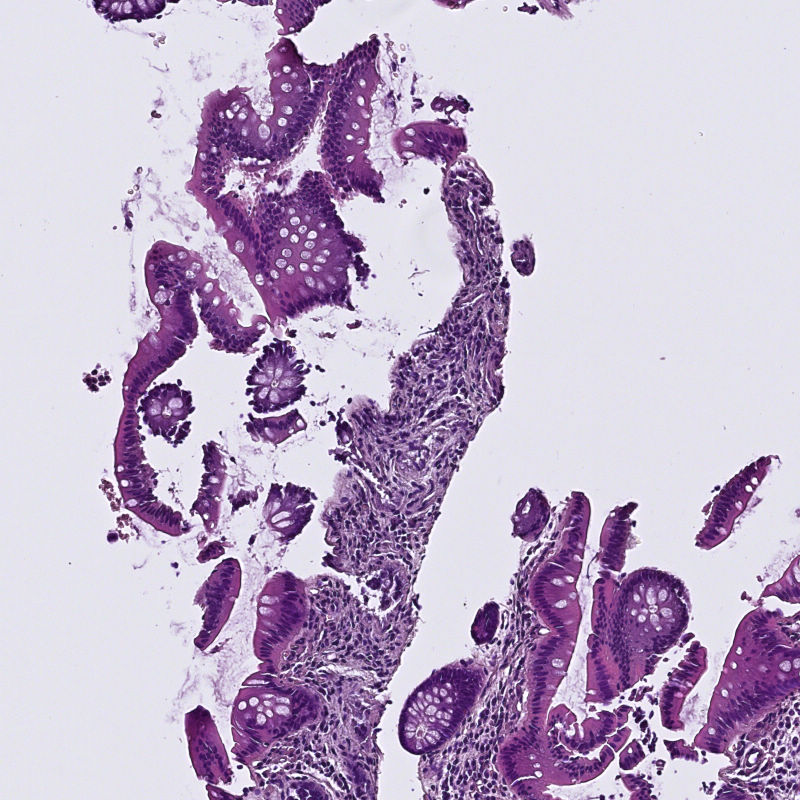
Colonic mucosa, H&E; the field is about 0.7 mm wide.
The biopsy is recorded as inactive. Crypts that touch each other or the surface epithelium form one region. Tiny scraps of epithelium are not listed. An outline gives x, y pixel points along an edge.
Epithelium:
93,3 106,18 121,22 151,19 161,13 168,3 180,0 93,0
330,0 218,0 254,7 273,5 282,26 281,40 269,55 271,112 263,115 237,86 215,92 203,108 194,167 186,184 246,271 265,313 254,315 248,326 242,325 240,309 220,281 209,275 210,268 198,253 160,241 147,254 145,283 159,323 138,344 124,375 114,474 125,507 173,537 188,533 193,526 154,494 153,472 146,462 140,430 146,425 174,447 190,431 187,417 193,402 189,394 175,384 146,389 185,353 197,335 199,324 191,297 198,298 197,309 213,336 212,347 243,355 267,328 286,325 289,319 315,308 348,307 352,288 348,270 353,269 359,281 370,274 360,255 362,247 344,229 332,188 320,172 307,172 290,193 262,194 250,210 235,192 221,192 233,161 252,159 268,170 286,162 313,128 331,91 319,146 321,163 339,186 363,193 378,204 384,202 385,179 369,157 375,95 382,82 377,43 366,42 344,59 323,66 308,64 289,37 300,33
393,137 393,146 399,155 411,159 424,158 446,166 456,162 468,146 462,129 432,120 414,122 400,129
282,341 272,343 263,350 247,377 252,404 262,414 294,404 306,390 303,381 308,370 296,357 296,351
213,443 203,448 201,462 204,472 201,476 201,487 198,497 190,509 190,513 198,515 202,524 207,528 212,527 218,519 222,492 227,477 223,455
258,491 241,490 236,494 231,494 228,497 231,502 231,510 233,512 238,511 240,508 257,501 259,497
305,422 297,410 292,410 281,416 253,419 246,426 246,431 255,442 275,445 303,430
273,483 262,507 262,515 275,538 287,543 299,535 309,522 314,510 312,497 303,487
582,492 567,500 561,543 531,584 531,602 545,633 528,662 525,715 499,755 507,784 522,799 562,799 545,792 550,784 591,781 614,759 615,751 623,770 645,757 637,740 627,742 631,731 623,723 629,706 602,710 598,719 587,717 579,726 564,704 551,705 567,674 583,616 579,580 592,510
534,490 519,502 512,516 513,531 527,541 540,534 550,517 550,508 546,499 541,493
632,503 616,507 600,533 598,577 592,588 592,632 587,639 585,703 606,704 650,672 677,642 690,618 685,588 668,573 644,568 622,584 618,582 631,542
770,459 763,457 749,465 714,499 710,516 696,537 698,546 709,550 725,541 749,505 760,501 755,493 771,470
289,571 277,573 256,600 253,654 259,662 233,703 233,757 207,710 199,707 186,717 189,755 206,783 209,799 238,799 222,786 233,780 231,760 240,770 251,766 276,740 319,716 321,706 314,694 280,679 283,654 308,613 305,584
233,557 225,558 216,566 196,596 197,603 204,610 201,630 195,639 195,646 199,650 205,650 219,636 239,596 242,570
493,605 487,605 478,614 472,627 472,636 476,643 480,645 490,642 498,628 500,619 498,611
799,555 765,589 759,607 738,625 711,695 707,721 689,745 682,738 664,741 673,758 691,761 707,752 722,754 776,703 799,695 799,646 787,646 777,631 778,611 764,607 764,599 772,596 799,604
480,669 450,664 434,672 409,696 398,723 398,738 405,750 420,757 428,756 456,735 472,712 484,683
697,640 691,644 684,658 670,674 661,692 660,714 662,723 667,729 673,731 683,727 683,723 678,717 685,695 707,668 707,651
279,791 280,799 326,799 320,787 307,779 290,780
622,777 625,786 631,792 629,799 655,799 655,796 651,793 650,784 643,779 644,776 642,774 634,776 628,773
Epithelium makes up about 45% of the tissue, in 20 regions, 7 cut by the border.